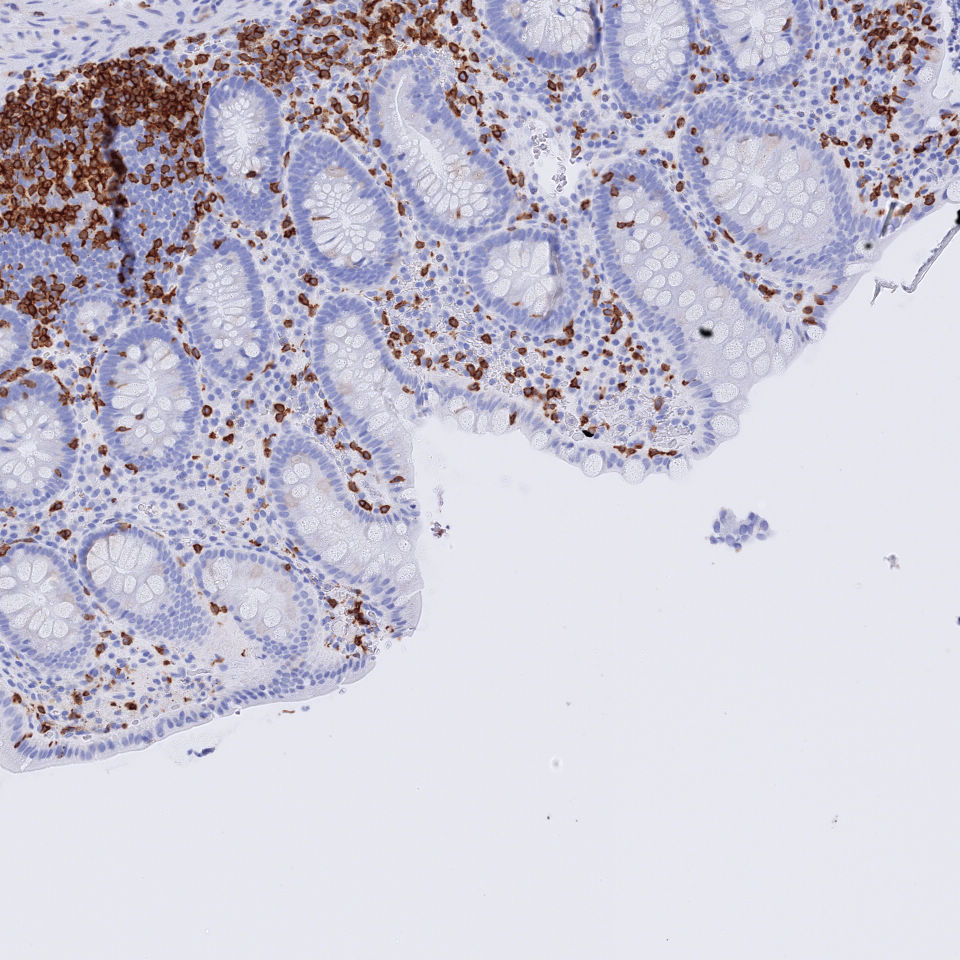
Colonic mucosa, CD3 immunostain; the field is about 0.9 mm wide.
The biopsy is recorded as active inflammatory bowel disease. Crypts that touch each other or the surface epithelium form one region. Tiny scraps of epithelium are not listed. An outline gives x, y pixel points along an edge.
Epithelium makes up about 50% of the tissue, in 13 regions, 7 cut by the border.
Epithelium:
222,83 203,112 209,177 244,222 263,226 278,213 286,176 296,233 315,265 357,289 385,283 403,242 388,196 349,149 321,134 301,141 285,173 279,98 254,79; excluding 356,203 360,203 365,207 363,214 369,217 367,221 362,222 360,225 364,230 365,235 359,243 354,241 351,234 351,227 348,226 344,228 342,226 341,215 339,211 342,210 344,214 350,218 351,207
959,178 895,213 871,210 859,202 824,138 789,123 755,118 732,99 707,97 689,109 678,140 679,160 701,206 764,270 806,281 809,300 799,313 783,313 756,295 709,249 649,165 626,158 601,176 592,198 592,237 612,290 665,346 697,408 699,433 687,447 664,454 577,443 532,405 473,384 421,375 392,351 373,309 344,294 330,297 317,313 311,367 390,503 373,508 355,498 333,457 294,431 282,435 269,454 267,495 307,560 372,599 391,639 411,636 422,608 423,580 414,557 421,522 416,499 402,492 414,487 411,433 423,417 453,417 460,429 479,433 484,415 485,430 495,433 495,416 506,410 503,433 519,429 530,442 544,434 544,451 582,471 592,454 602,458 601,473 615,471 624,478 632,460 640,463 640,479 651,473 670,476 674,460 683,459 690,469 691,457 709,455 738,433 747,393 774,371 774,361 779,358 785,369 816,341 811,327 825,333 829,316 866,272 849,274 849,266 875,263 910,225 945,203 958,204 948,190 956,190
396,60 376,73 365,100 371,141 426,228 459,242 485,235 515,205 515,178 448,106 427,63; excluding 397,92 400,96 398,100 399,108 406,113 405,120 425,136 439,139 443,153 458,156 449,164 454,176 459,177 460,172 466,169 469,171 466,179 473,185 481,187 478,192 470,191 467,200 456,208 448,207 443,211 437,209 439,204 437,195 432,193 431,189 440,181 431,169 427,167 421,169 419,167 422,163 421,160 405,145 398,135 393,124 393,104
483,0 494,39 546,71 585,67 604,40 607,80 640,114 672,107 692,75 700,46 692,0 551,0 548,16 540,5 545,0; excluding 661,27 661,39 654,47 649,45 645,39 632,46 628,46 625,42 628,36 636,33 643,33 649,19 653,19
699,0 708,21 707,39 741,82 755,89 774,89 800,76 814,47 813,12 809,0 784,0 779,6 785,12 785,21 780,29 759,33 766,46 779,42 787,45 785,54 773,53 769,56 757,46 754,33 745,28 744,20 736,21 729,17 737,10 735,3
942,0 906,0 921,11 920,37 891,100 896,121 909,139 935,135 959,113 959,100 951,101 951,94 941,99 933,94 945,54
220,235 200,243 181,271 176,295 203,363 235,384 260,371 273,327 253,255 237,239
474,247 467,278 485,307 535,333 572,321 584,285 577,260 558,236 538,228 514,229; excluding 546,243 548,248 548,272 546,275 552,279 553,287 546,293 541,310 538,311 535,304 526,303 524,299 526,289 522,287 510,288 506,293 497,295 494,290 503,277 503,270 511,263 512,248 517,246 517,254 521,257 524,254 531,255 539,245
45,373 31,374 0,393 3,510 30,511 55,500 69,486 78,461 75,414 66,393
4,307 0,307 0,381 27,357 31,346 31,331 26,320
108,292 98,291 73,300 68,305 63,322 63,331 74,347 93,345 114,329 122,318 122,304
150,323 127,331 108,350 98,373 97,425 114,458 133,472 156,475 189,456 203,399 185,345
0,550 0,632 48,670 74,671 99,651 99,622 89,595 146,640 196,652 222,673 233,664 233,646 219,619 228,617 256,663 208,701 87,742 39,737 20,696 0,682 0,766 13,773 142,750 211,721 215,713 223,717 330,693 375,666 372,654 337,655 321,646 313,593 293,565 263,553 214,547 187,569 162,537 126,522 82,541 77,575 62,556 41,545; excluding 267,593 269,596 264,602 261,602 258,599 256,600 254,604 256,606 256,610 252,616 249,615 251,611 251,605 249,603 247,604 250,607 247,612 247,617 245,618 241,614 240,609 244,606 244,603 248,599 248,596 245,593 249,587 253,589 258,588; excluding 47,579 52,587 42,593 45,598 45,602 42,606 57,607 61,603 68,603 74,609 73,613 64,619 64,622 68,626 67,632 64,636 52,635 44,638 40,635 39,630 32,629 29,623 27,622 22,626 18,626 16,624 16,619 26,612 28,608 35,607 37,605 32,600 28,600 28,597 30,596 28,592 39,592 40,586